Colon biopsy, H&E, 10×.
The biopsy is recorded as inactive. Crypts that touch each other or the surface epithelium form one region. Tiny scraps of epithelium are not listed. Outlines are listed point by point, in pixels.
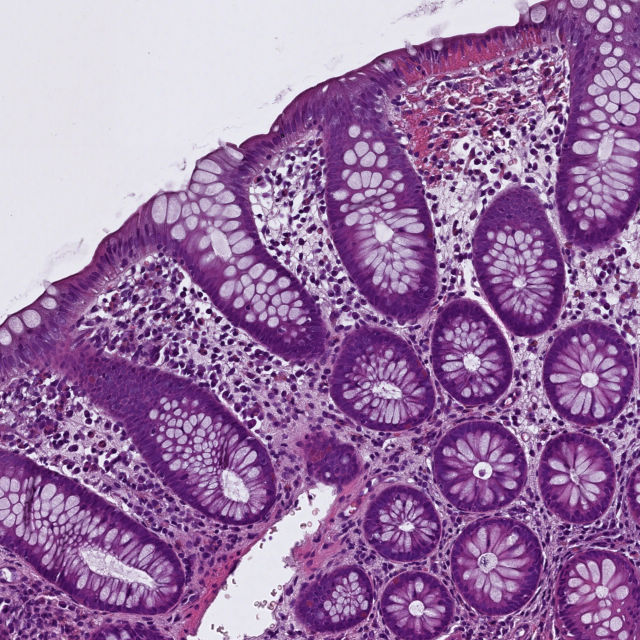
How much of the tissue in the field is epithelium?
About 60%.
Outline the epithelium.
639,0 544,0 514,24 410,44 301,93 267,132 201,158 184,188 154,195 81,271 0,326 0,391 30,371 57,370 127,430 157,477 192,508 228,526 265,520 278,481 263,444 190,380 77,346 79,317 133,265 167,254 270,351 293,361 318,357 328,337 321,311 266,249 252,189 284,149 319,131 329,232 377,311 417,321 438,289 437,245 423,186 391,126 391,103 435,75 558,45 570,66 556,175 561,227 579,247 607,247 639,206
515,186 482,214 474,235 473,265 484,296 505,326 534,337 558,318 567,289 566,266 544,206 533,192
353,332 330,379 336,405 378,432 402,433 422,424 435,407 436,393 412,347 385,329
455,301 435,323 431,342 434,372 443,387 466,406 492,404 512,380 514,363 509,346 479,305
586,320 556,338 544,360 542,380 560,416 595,427 625,408 636,383 639,390 639,354 636,368 630,347 613,328
0,448 1,546 97,611 154,617 178,604 186,578 165,541 74,479
310,435 301,444 307,473 340,491 354,483 363,469 355,448 326,433
396,484 383,490 371,502 363,521 363,531 368,543 381,556 408,563 425,558 436,548 442,524 435,507 422,491
465,422 454,427 436,448 435,481 443,496 461,510 498,510 514,501 527,482 529,468 524,450 515,436 496,422
565,433 551,441 542,454 539,488 554,514 564,521 585,525 606,511 617,486 613,457 602,443 579,433
639,465 627,481 626,494 630,512 639,523
90,639 170,639 142,624 110,624 100,627
363,569 341,566 302,590 295,605 297,621 323,635 360,625 372,610 375,598 373,584
401,574 382,595 380,613 384,622 401,639 439,638 447,631 455,615 455,604 448,590 427,573 409,571
484,518 467,526 453,543 451,574 472,607 500,617 519,611 530,600 544,558 537,536 512,518
568,560 557,576 555,618 567,639 639,639 639,573 617,552 587,549